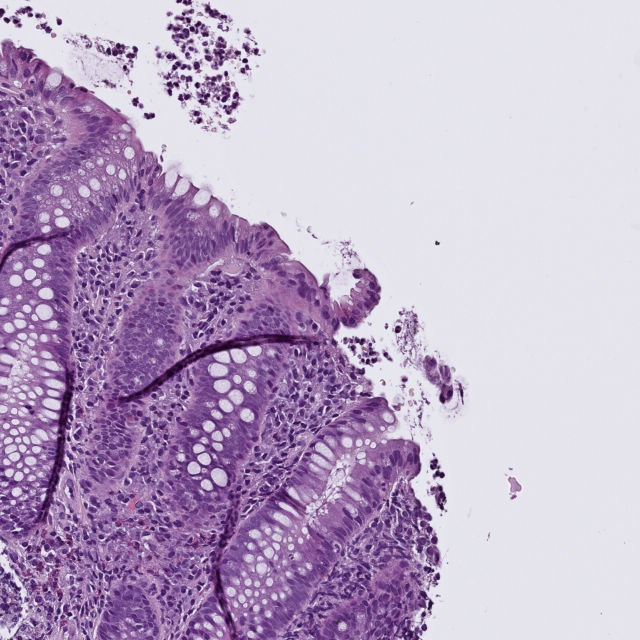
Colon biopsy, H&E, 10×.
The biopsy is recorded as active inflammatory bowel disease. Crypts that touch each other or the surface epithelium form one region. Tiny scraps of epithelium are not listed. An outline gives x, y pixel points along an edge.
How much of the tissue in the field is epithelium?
About 50%.
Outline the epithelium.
0,42 0,80 54,105 66,122 61,146 25,182 0,256 0,538 29,537 53,502 66,463 76,381 76,254 134,199 147,200 160,223 160,268 126,311 108,361 85,466 92,482 108,487 124,475 141,434 144,395 170,370 182,338 188,282 218,260 249,261 265,282 233,336 200,353 192,400 165,460 172,506 189,526 199,527 223,502 258,440 296,320 307,314 333,333 355,328 379,303 381,286 372,272 358,269 350,292 333,299 291,257 273,227 251,223 212,195 199,203 201,190 191,182 180,192 182,176 168,182 127,117 29,49
427,355 422,360 424,373 428,380 439,388 438,398 444,404 453,396 454,389 450,383 450,369 445,364 438,364 433,357
386,399 363,399 313,439 213,567 179,639 278,639 383,495 422,470 420,445 388,436 399,422
120,585 108,601 97,639 160,639 158,613 143,587
411,563 404,558 384,563 357,600 329,617 319,639 394,639 427,602